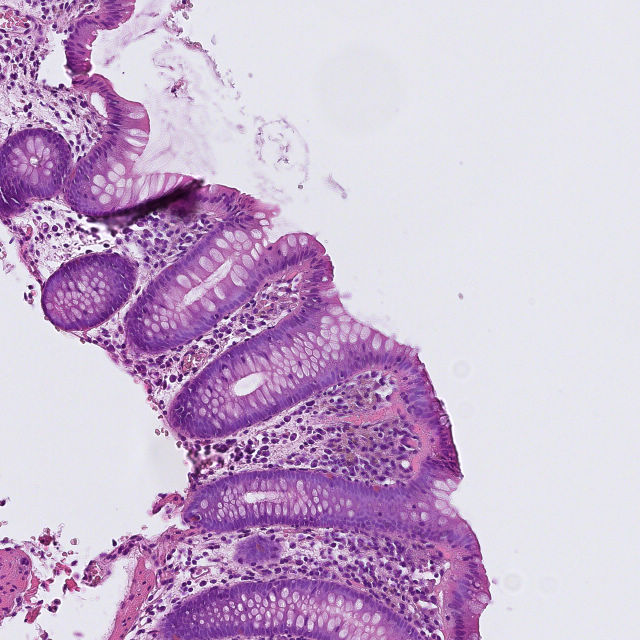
Colonic mucosa, H&E; the field is about 0.6 mm wide.
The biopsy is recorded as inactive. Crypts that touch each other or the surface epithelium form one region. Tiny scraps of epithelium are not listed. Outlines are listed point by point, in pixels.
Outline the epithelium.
(99, 0) (97, 11) (70, 27) (64, 52) (74, 87) (89, 98) (96, 94) (103, 104) (101, 136) (76, 165) (63, 137) (50, 129) (25, 129) (0, 147) (0, 217) (18, 215) (48, 199) (61, 199) (103, 224) (152, 212) (185, 222) (197, 213) (213, 213) (216, 225) (154, 279) (126, 315) (127, 340) (143, 355) (202, 337) (267, 283) (298, 277) (295, 310) (231, 346) (188, 382) (171, 403) (168, 424) (194, 439) (219, 439) (270, 420) (360, 372) (379, 370) (397, 380) (398, 403) (423, 434) (416, 471) (396, 485) (302, 468) (230, 473) (180, 504) (184, 521) (216, 534) (268, 527) (334, 529) (434, 543) (450, 564) (444, 586) (445, 639) (480, 639) (480, 617) (492, 598) (479, 540) (451, 503) (462, 479) (452, 424) (413, 348) (347, 310) (334, 283) (332, 261) (314, 236) (295, 231) (269, 240) (273, 208) (234, 188) (177, 172) (138, 169) (150, 137) (149, 115) (107, 78) (91, 72) (98, 32) (127, 22) (136, 0)
(132, 261) (118, 253) (97, 252) (64, 264) (41, 289) (45, 317) (67, 332) (82, 332) (109, 321) (135, 288) (138, 272)
(425, 639) (407, 618) (369, 593) (301, 577) (206, 589) (175, 607) (157, 628) (161, 639)
(236, 549) (236, 554) (242, 562) (253, 565) (276, 560) (283, 547) (280, 540) (274, 536) (257, 535) (241, 543)
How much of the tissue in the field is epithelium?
About 50%.